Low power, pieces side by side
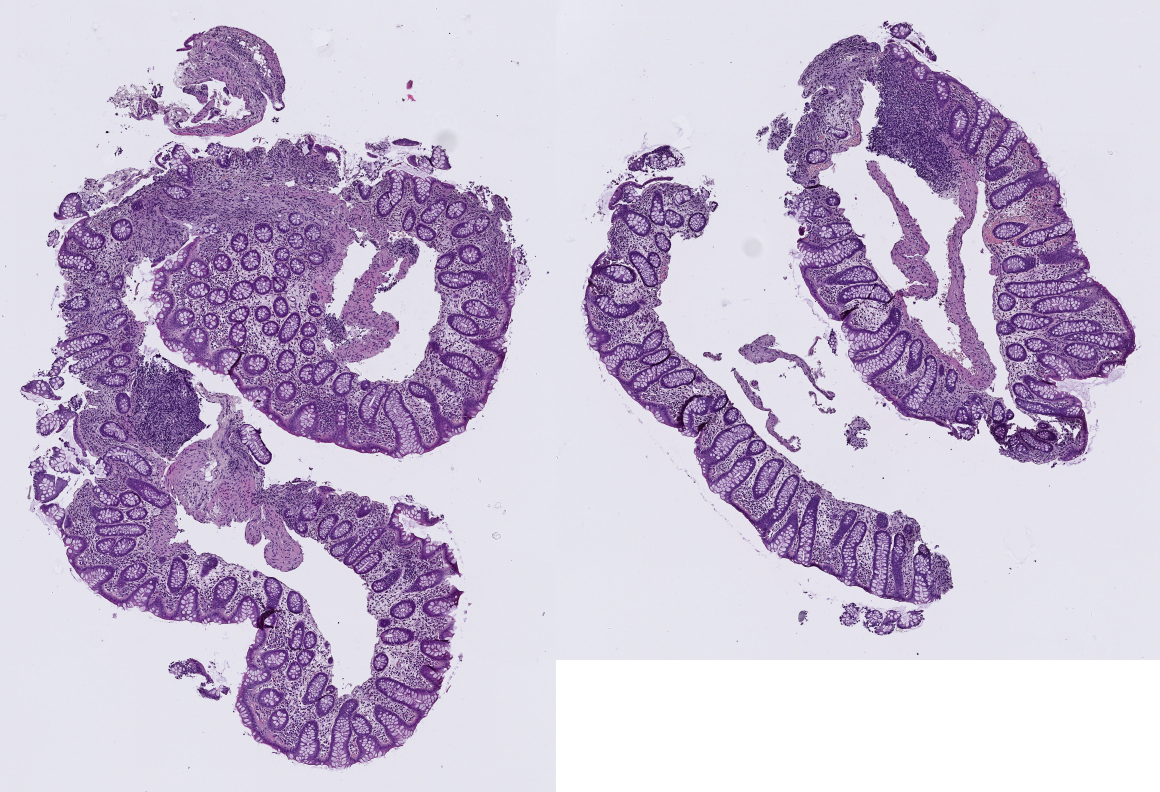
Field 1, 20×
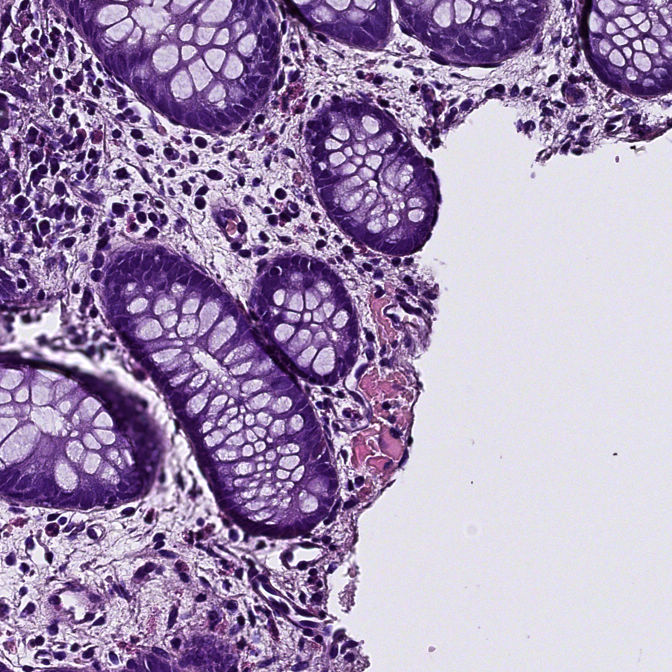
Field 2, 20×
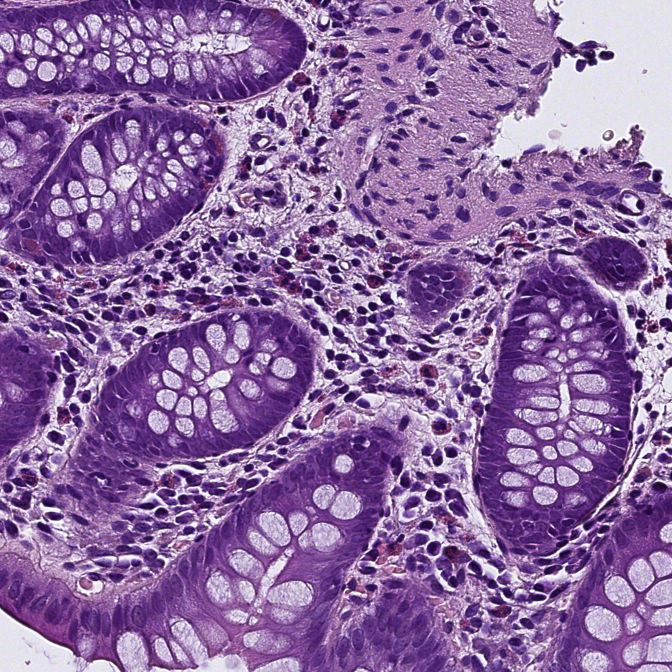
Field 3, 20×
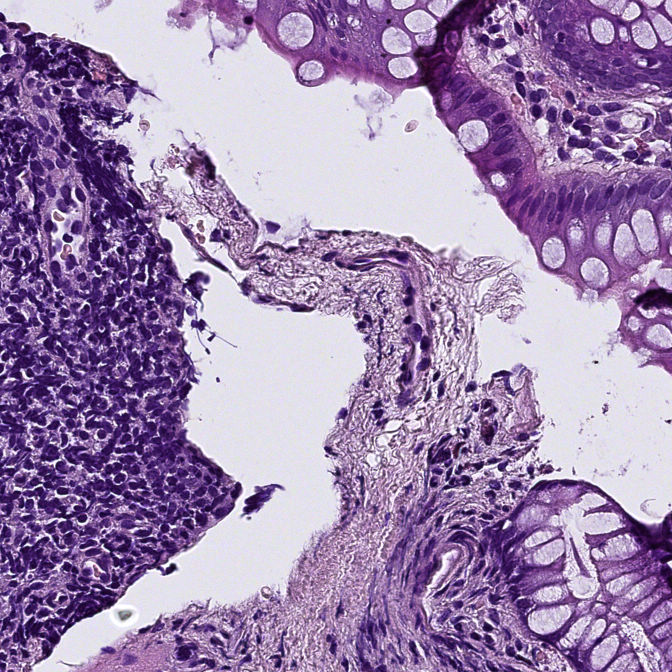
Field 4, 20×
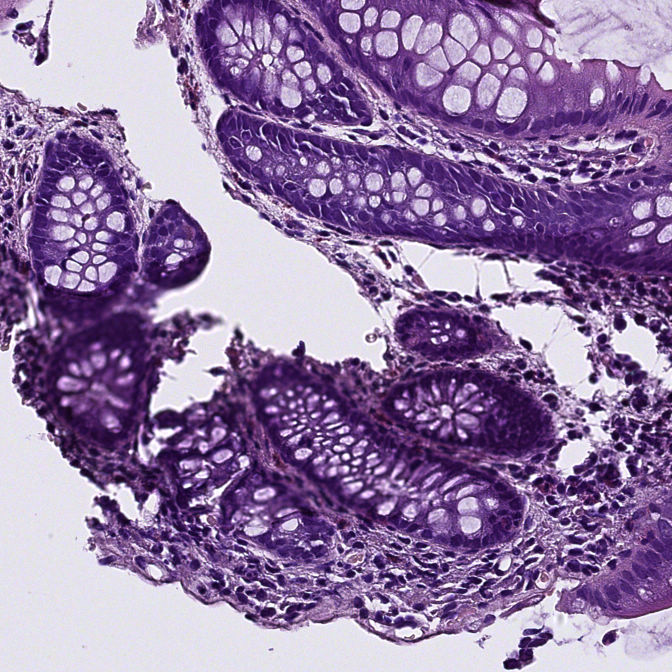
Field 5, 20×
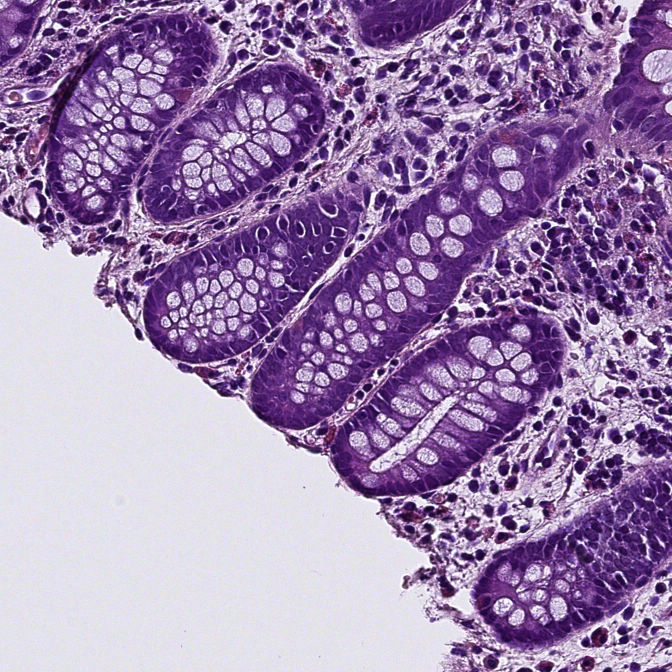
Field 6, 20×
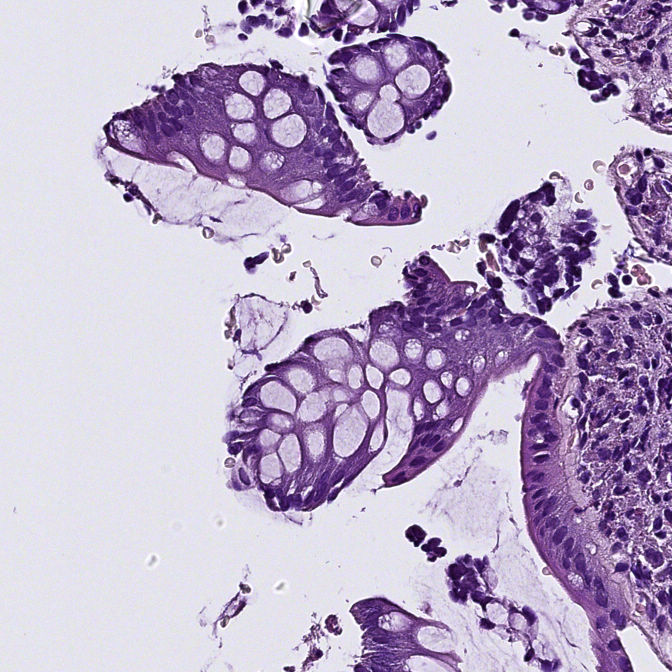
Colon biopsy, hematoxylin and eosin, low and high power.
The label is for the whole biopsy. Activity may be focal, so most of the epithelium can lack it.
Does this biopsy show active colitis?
Inactive: the epithelium is free of neutrophils.